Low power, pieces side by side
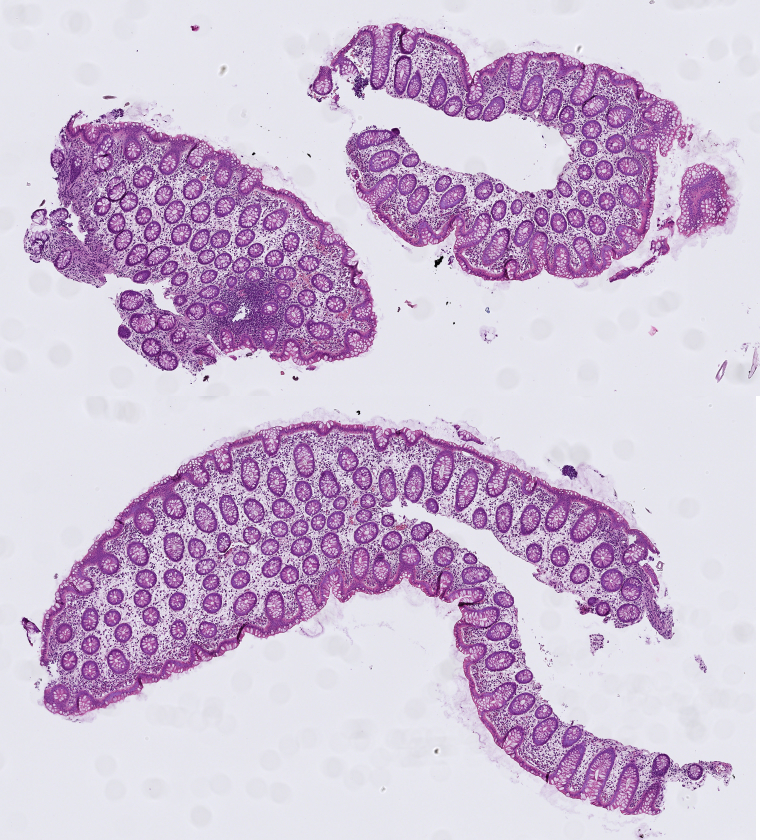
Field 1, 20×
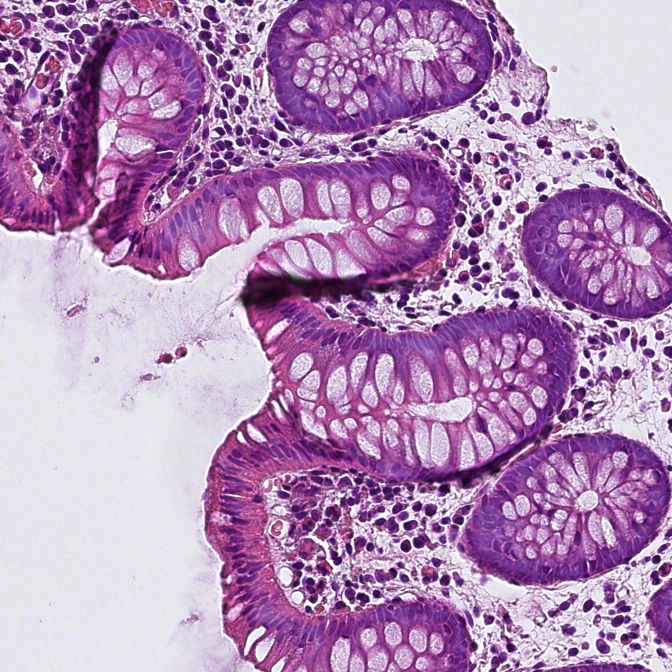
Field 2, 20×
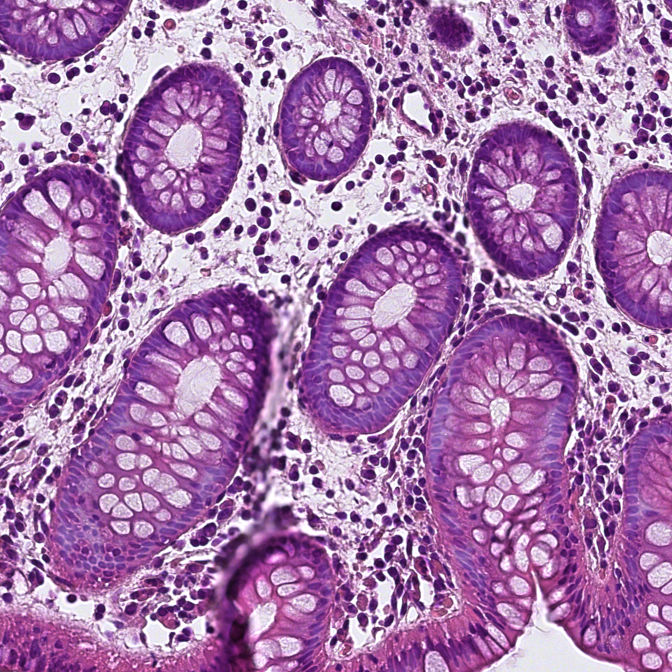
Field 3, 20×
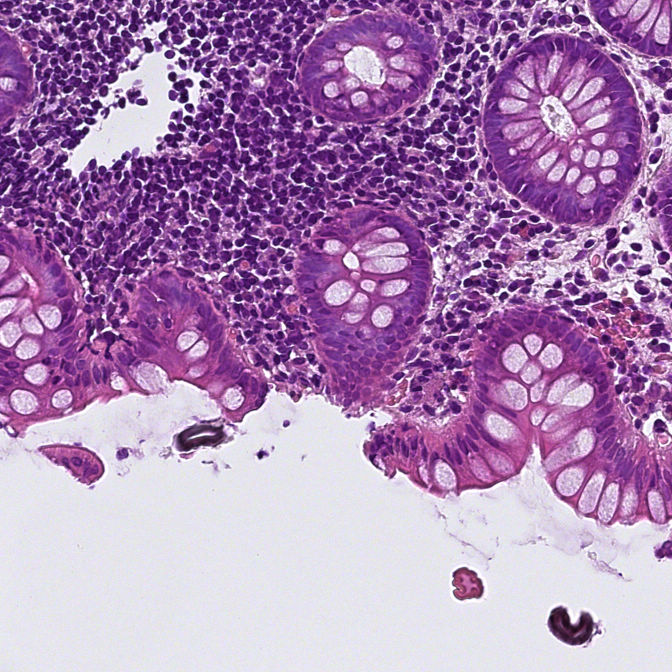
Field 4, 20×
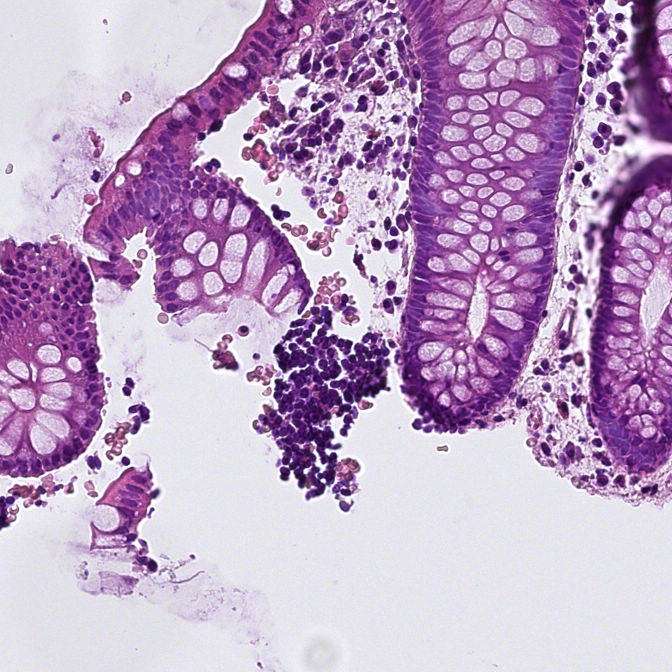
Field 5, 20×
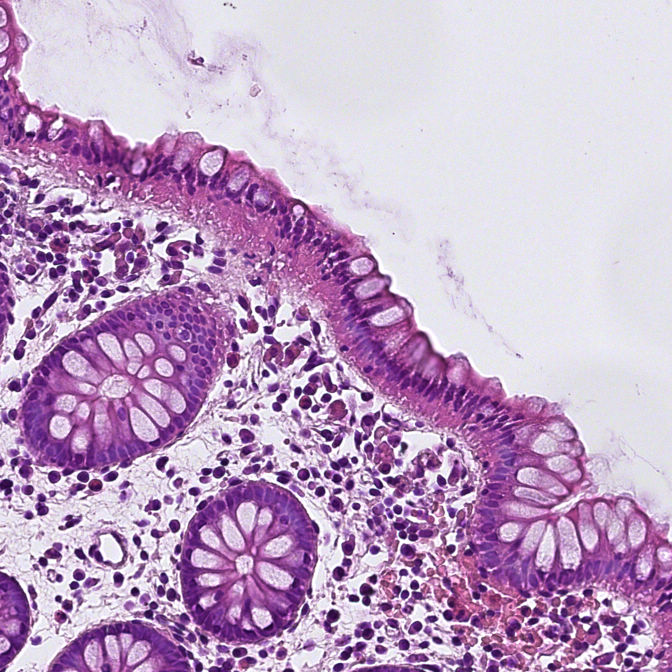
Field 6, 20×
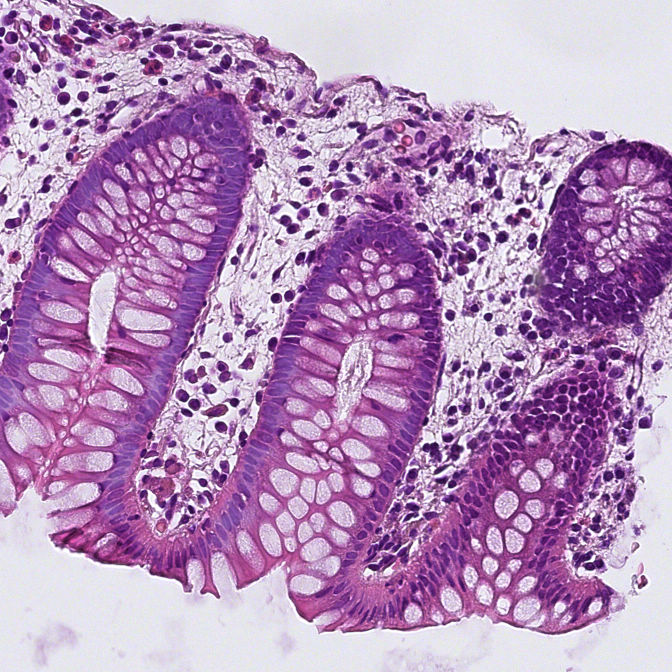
Colon biopsy, hematoxylin and eosin, low and high power.
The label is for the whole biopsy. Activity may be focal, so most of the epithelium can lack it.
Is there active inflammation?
Inactive: the epithelium is free of neutrophils.